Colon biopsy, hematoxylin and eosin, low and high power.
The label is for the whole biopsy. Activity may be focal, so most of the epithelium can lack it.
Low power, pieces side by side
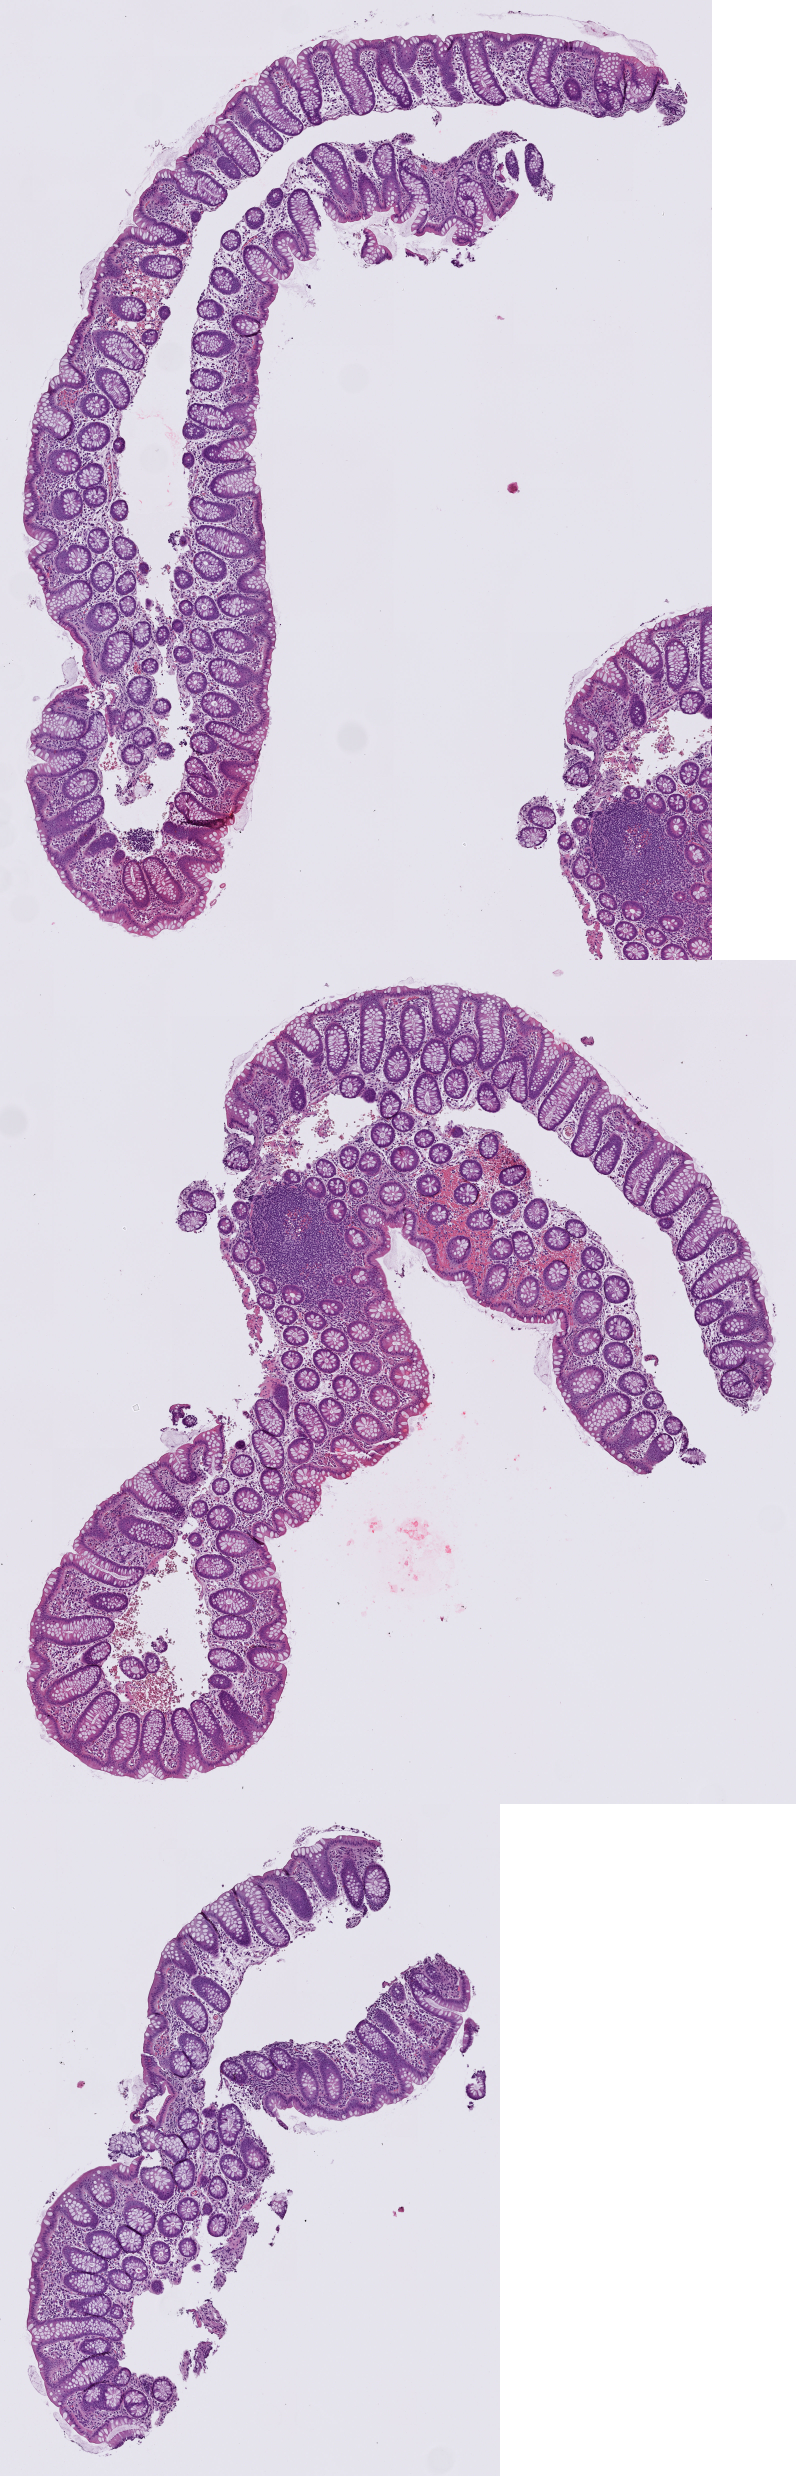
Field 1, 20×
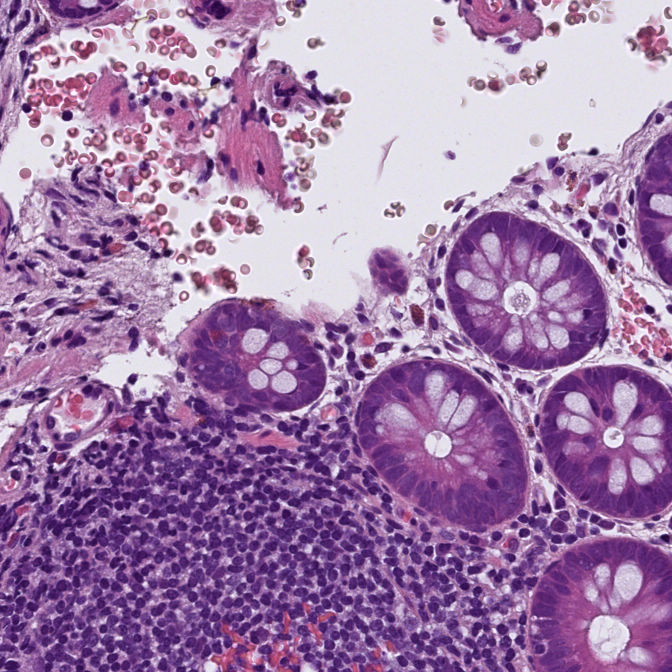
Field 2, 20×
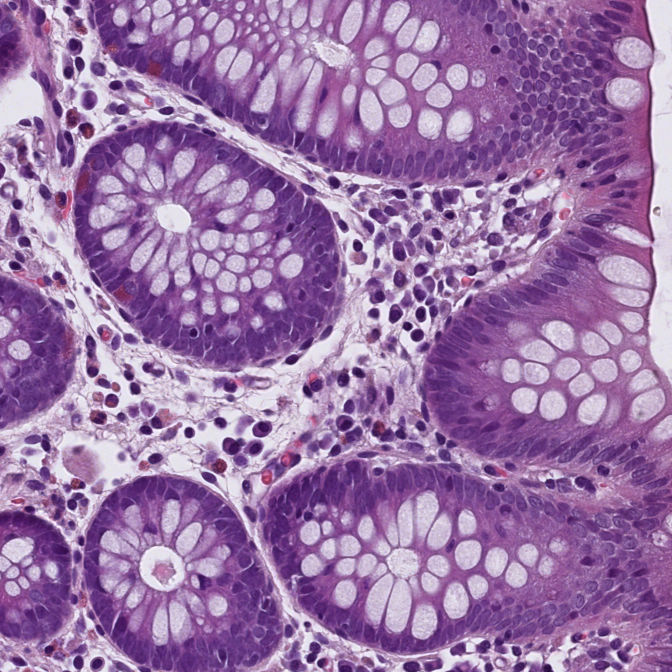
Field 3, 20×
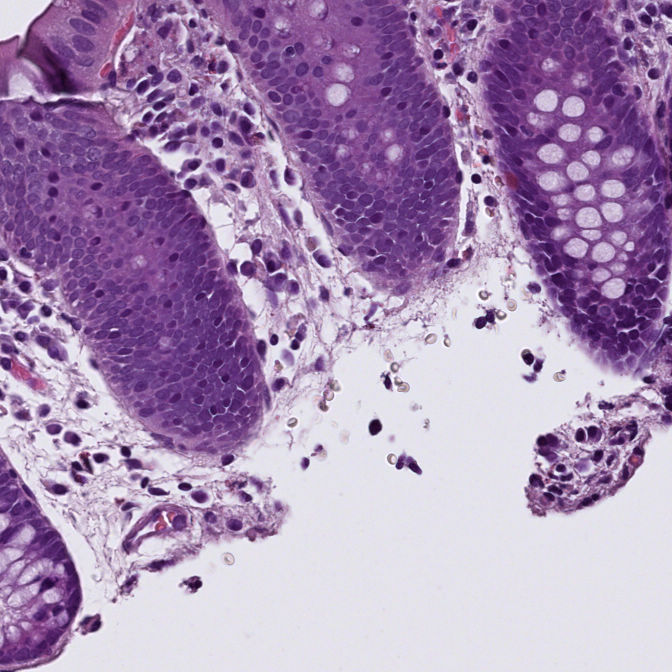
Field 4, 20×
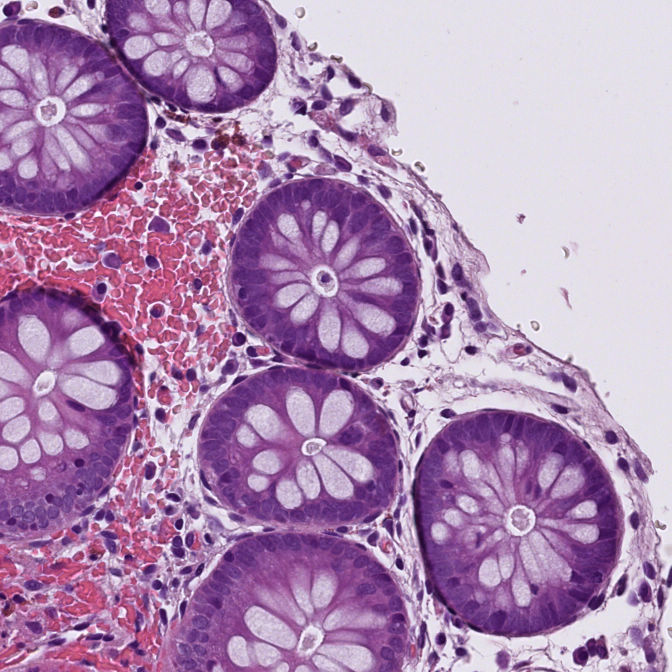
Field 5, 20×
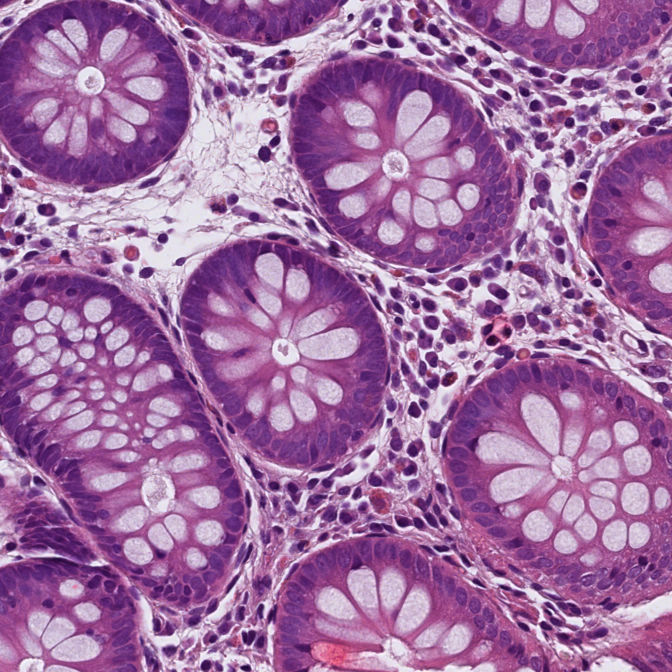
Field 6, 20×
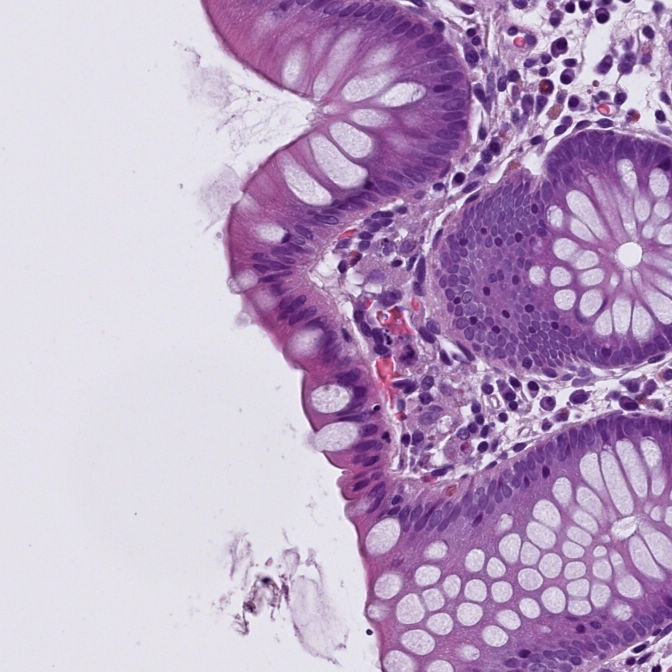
No active colitis: no neutrophils within the epithelium.